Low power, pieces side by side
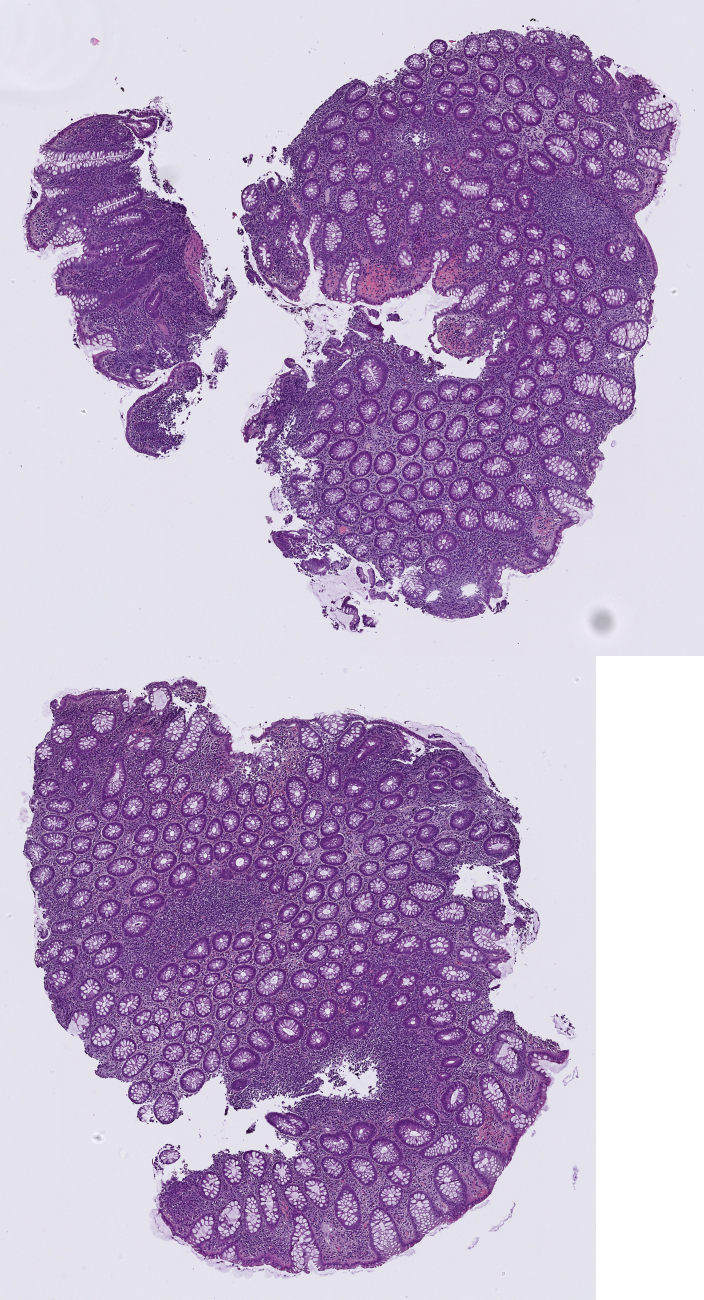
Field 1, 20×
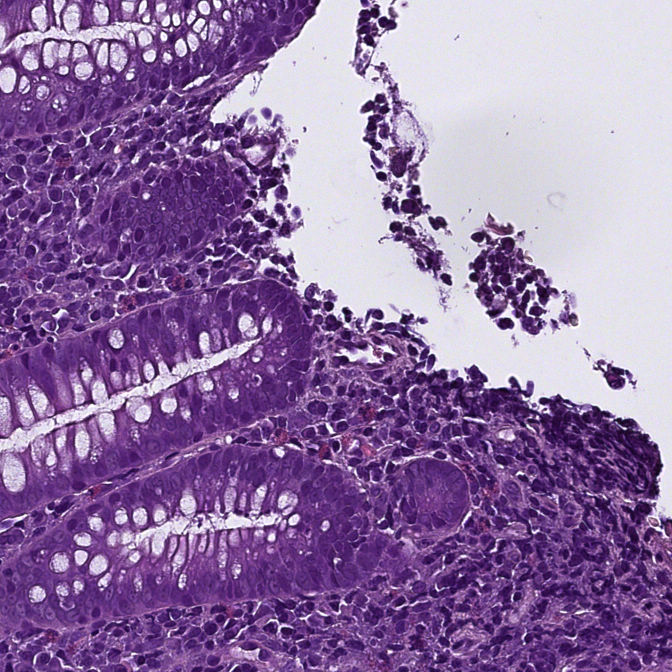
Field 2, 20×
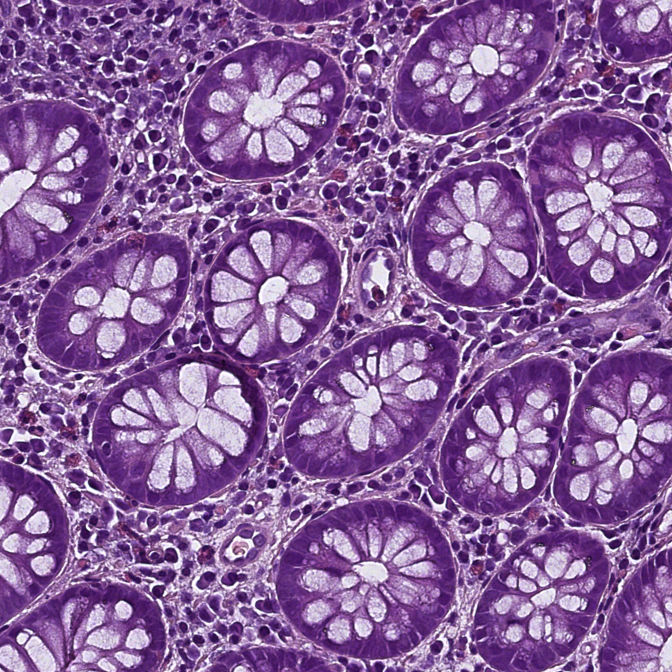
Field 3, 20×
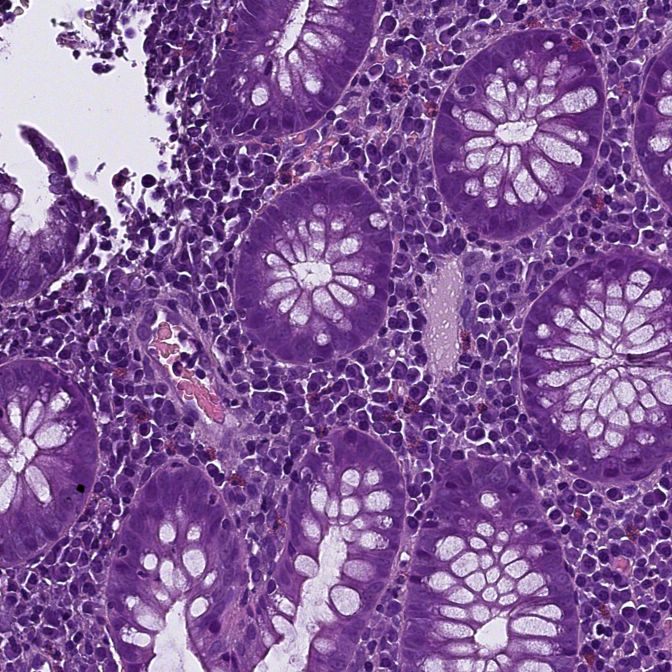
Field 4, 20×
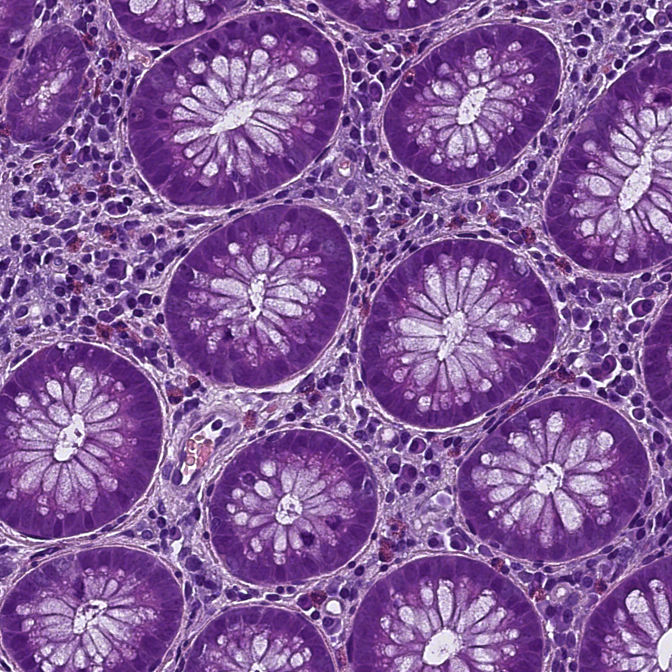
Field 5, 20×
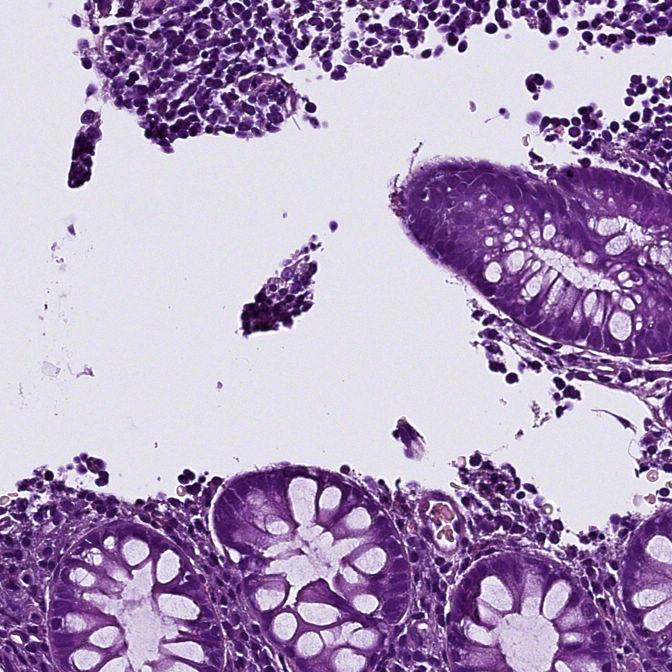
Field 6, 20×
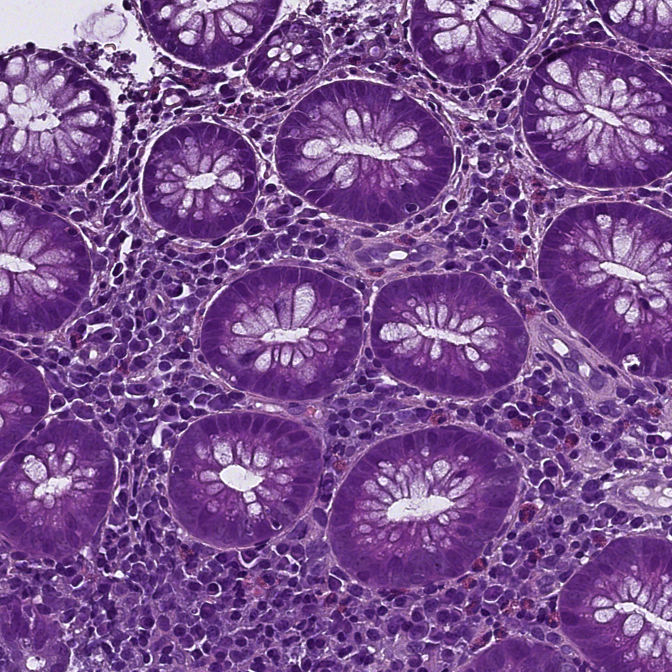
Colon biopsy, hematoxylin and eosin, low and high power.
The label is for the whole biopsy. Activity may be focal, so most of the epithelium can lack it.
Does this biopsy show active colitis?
Inflammatory bowel disease, active.